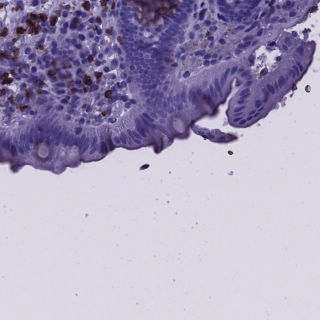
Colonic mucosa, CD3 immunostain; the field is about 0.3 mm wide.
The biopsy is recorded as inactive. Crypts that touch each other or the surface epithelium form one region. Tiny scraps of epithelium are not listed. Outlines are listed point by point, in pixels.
Epithelium makes up about 50% of the tissue, in 2 regions, 2 cut by the border.
Epithelium:
0,163 63,171 100,161 115,149 163,146 192,133 217,144 235,142 236,133 197,122 216,118 226,104 225,124 258,123 311,68 317,43 285,31 270,69 257,72 234,61 182,78 175,52 198,0 119,0 118,42 133,106 112,124 84,127 67,117 61,100 44,97 28,119 0,127
220,12 230,22 244,23 250,18 258,8 262,0 215,0